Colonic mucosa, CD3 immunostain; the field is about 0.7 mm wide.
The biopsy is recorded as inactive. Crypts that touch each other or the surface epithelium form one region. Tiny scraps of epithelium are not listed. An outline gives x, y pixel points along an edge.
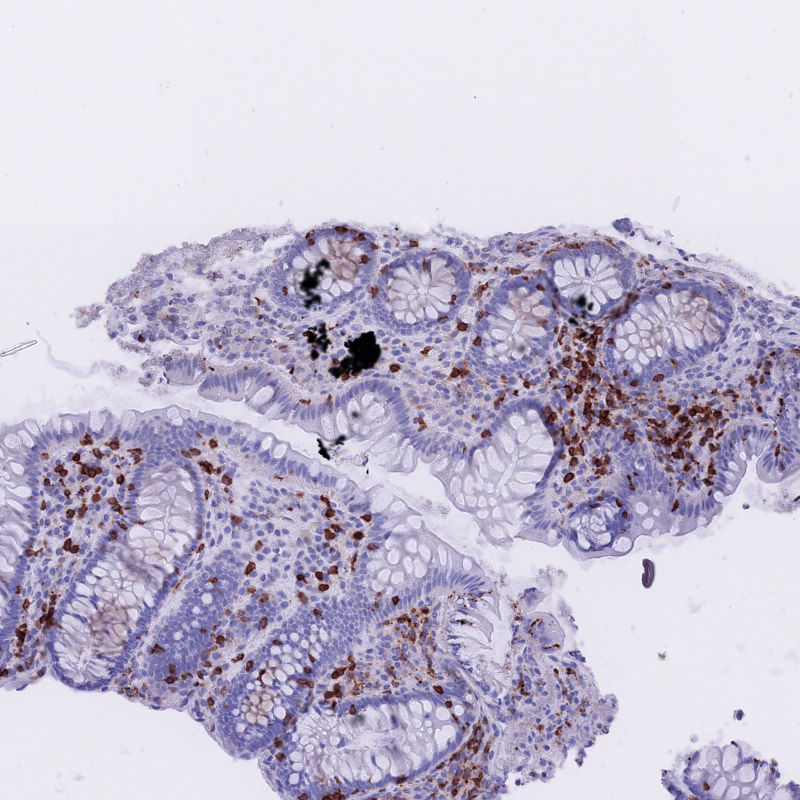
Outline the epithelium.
265,285 285,309 310,314 333,311 371,282 366,308 375,324 388,333 414,336 458,316 470,296 472,275 463,261 444,250 407,248 374,280 373,238 333,225 310,231 270,267
734,306 716,287 695,281 630,293 635,267 618,247 575,242 547,255 535,275 494,292 477,314 470,351 477,367 494,377 521,373 547,355 570,314 608,324 604,363 614,379 630,388 653,387 724,343 735,327
163,364 166,381 173,387 194,387 207,401 242,402 269,421 297,426 332,445 349,440 376,445 386,441 394,453 386,469 411,473 419,461 427,464 452,505 471,515 487,543 495,547 520,539 551,547 561,544 580,559 623,557 634,549 639,537 670,532 681,537 709,526 737,490 753,457 755,472 764,483 782,482 799,471 799,379 788,381 781,390 776,428 748,422 724,429 709,460 706,486 698,495 689,494 664,471 637,433 619,428 612,437 613,476 605,489 571,512 558,514 550,504 549,490 564,443 556,413 537,398 512,402 479,437 462,442 422,423 400,389 383,379 367,379 334,395 306,398 263,365 213,366 181,351 168,355
0,425 0,662 25,611 41,471 52,453 101,442 136,458 123,509 45,624 57,678 94,692 126,668 204,539 207,499 196,462 223,449 273,481 327,495 368,526 343,595 297,611 233,679 216,717 232,755 274,749 279,781 294,799 346,799 411,782 456,753 481,704 495,723 508,723 508,671 471,656 480,642 465,633 491,636 487,614 500,614 500,590 471,556 425,523 409,523 419,513 401,496 377,509 379,485 362,488 271,431 175,404; excluding 453,597 441,635 446,644 442,665 449,676 447,684 431,690 359,700 306,699 307,691 321,675 353,653 373,630 424,599
232,551 222,551 203,568 158,630 148,652 154,686 186,678 215,646 217,632 239,598 242,561
284,601 274,594 254,595 234,618 233,633 238,638 262,634 281,619 286,610
529,586 515,602 518,610 516,620 536,648 552,654 565,645 564,632 555,616 538,608 548,598 548,594 542,589
685,759 682,779 698,799 799,799 797,785 781,784 772,764 737,744 698,749
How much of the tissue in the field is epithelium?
About 50%.